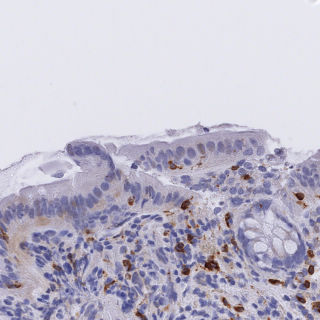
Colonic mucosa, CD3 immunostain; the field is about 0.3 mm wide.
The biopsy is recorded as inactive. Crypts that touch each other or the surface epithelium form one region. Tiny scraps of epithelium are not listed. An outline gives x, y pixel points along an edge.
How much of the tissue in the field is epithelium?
About 40%.
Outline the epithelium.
269,133 225,128 147,143 68,143 65,160 39,165 41,172 53,175 51,182 25,185 0,201 0,295 36,287 23,243 33,230 68,225 101,231 132,211 192,209 198,194 165,184 165,173 269,157
319,151 298,163 284,177 279,198 255,201 238,218 239,249 261,271 284,273 301,265 308,257 308,245 297,224 295,205 319,201